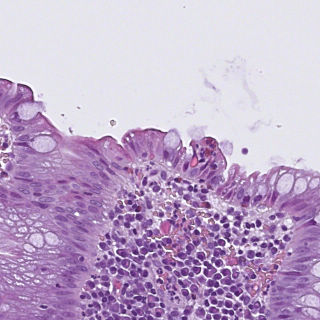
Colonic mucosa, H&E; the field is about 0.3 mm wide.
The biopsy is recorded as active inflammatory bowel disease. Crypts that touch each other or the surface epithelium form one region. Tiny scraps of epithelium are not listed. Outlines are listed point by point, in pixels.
Epithelium makes up about 55% of the tissue, in 1 region, 1 cut by the border.
Epithelium:
0,80 0,118 14,138 0,181 0,319 77,319 112,199 143,162 169,165 232,205 286,214 292,250 271,279 265,314 319,319 318,173 280,166 247,174 227,165 211,137 191,140 188,153 176,130 135,129 120,142 69,137 27,86